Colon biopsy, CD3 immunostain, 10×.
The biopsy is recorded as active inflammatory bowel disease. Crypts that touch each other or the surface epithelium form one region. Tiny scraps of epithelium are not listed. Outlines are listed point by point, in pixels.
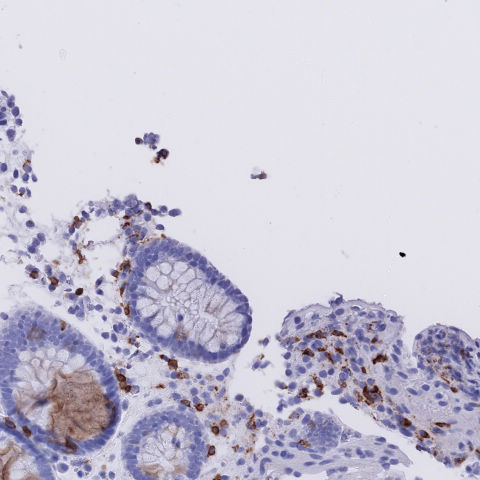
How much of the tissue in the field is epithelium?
About 35%.
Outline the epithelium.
(144, 247) (125, 284) (125, 310) (136, 327) (187, 360) (218, 363) (238, 354) (252, 330) (245, 295) (187, 245) (157, 238)
(15, 312) (0, 331) (0, 396) (6, 412) (55, 450) (85, 455) (101, 449) (121, 416) (113, 368) (63, 319) (40, 306)
(0, 418) (0, 479) (56, 479) (43, 452) (14, 425)
(133, 426) (122, 449) (125, 468) (132, 477) (200, 478) (210, 455) (210, 442) (196, 416) (164, 409)
(318, 413) (307, 422) (300, 443) (310, 451) (330, 451) (338, 446) (344, 435) (344, 429) (333, 416)